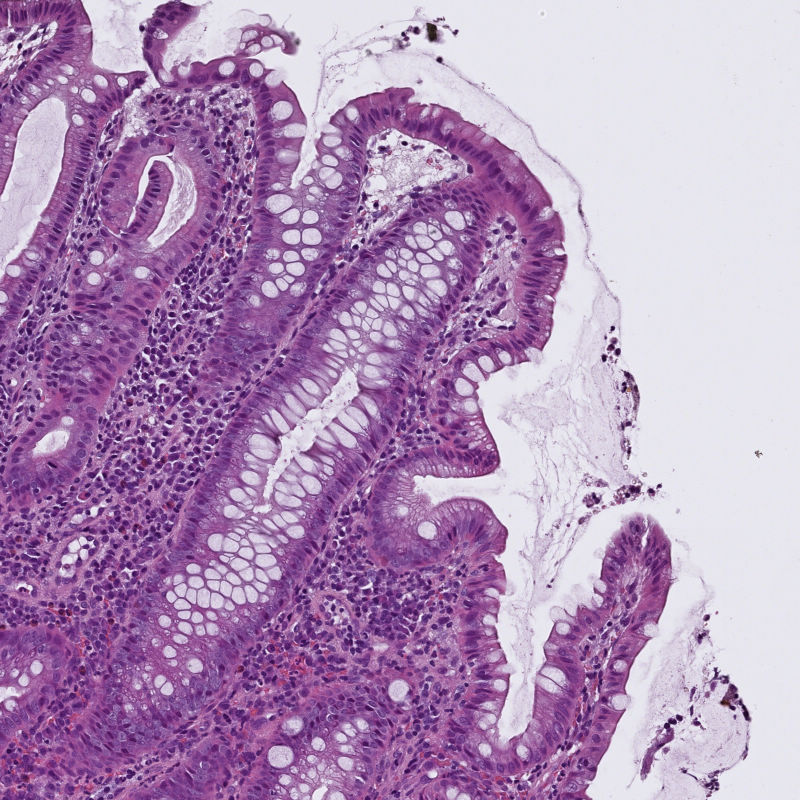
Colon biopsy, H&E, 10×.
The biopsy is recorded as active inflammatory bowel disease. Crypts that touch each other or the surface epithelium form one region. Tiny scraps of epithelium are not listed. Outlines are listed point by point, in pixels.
Epithelium:
192,120 128,138 105,172 102,227 72,263 72,310 42,343 43,405 0,485 18,507 61,490 82,470 110,391 158,300 214,230 226,170 209,133; excluding 165,156 174,163 182,162 191,171 196,190 195,207 191,216 163,244 152,247 151,236 164,216 174,182 168,163 159,158
0,0 0,31 57,25 38,55 0,90 0,201 29,114 56,98 67,119 51,199 0,280 0,344 59,253 105,125 150,79 167,91 239,85 252,97 257,119 254,230 203,358 201,387 209,395 274,349 305,309 353,227 372,137 398,131 444,147 473,167 464,179 420,185 408,194 401,214 341,277 281,369 227,427 175,541 132,607 93,705 69,733 69,768 84,776 113,771 224,698 242,655 288,603 335,511 391,436 424,349 475,285 496,216 510,214 524,246 513,282 514,322 462,351 431,388 431,415 444,442 382,469 369,496 367,544 382,563 402,569 436,563 456,547 470,554 473,567 458,607 458,648 470,684 441,743 452,760 494,777 515,777 555,753 569,733 584,681 580,642 609,619 627,581 640,589 608,660 595,716 556,798 592,799 587,790 626,711 619,702 627,697 631,669 651,639 648,628 659,624 674,580 668,538 650,517 637,514 623,524 605,552 593,596 553,624 534,677 527,727 504,741 499,724 511,668 496,624 507,590 498,559 508,529 473,497 433,505 416,492 414,479 483,477 500,464 480,381 469,370 488,380 529,362 551,337 568,257 565,226 539,179 513,150 456,111 391,87 350,101 329,119 314,142 310,169 293,187 307,119 295,93 273,82 273,70 256,57 275,48 292,52 287,33 255,23 242,30 231,54 176,60 168,68 169,48 197,14 172,0 145,29 147,69 116,72 93,62 94,32 81,0; excluding 352,372 356,378 357,393 343,412 348,417 353,412 356,412 363,420 357,424 358,427 356,429 353,429 340,417 337,416 324,428 324,434 318,435 309,449 301,451 289,462 280,475 272,482 271,490 269,494 265,496 264,493 270,475 269,471 276,465 283,449 282,438 292,431 311,410 317,409 331,395 335,386 339,383 347,370
46,628 0,630 0,691 13,691 0,701 0,755 46,707 67,668 68,644
230,742 226,738 206,740 176,770 126,799 210,799 234,759
422,673 384,660 352,685 292,703 263,739 238,799 313,799 323,786 321,799 363,799 420,701
411,799 493,799 476,783 460,779 439,778 438,777 431,778 427,780 423,787 416,791
Epithelium makes up about 55% of the tissue, in 6 regions, 6 cut by the border.